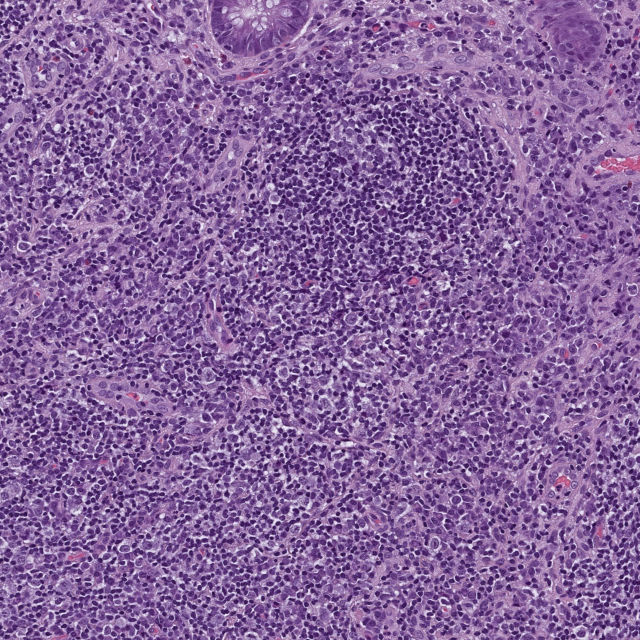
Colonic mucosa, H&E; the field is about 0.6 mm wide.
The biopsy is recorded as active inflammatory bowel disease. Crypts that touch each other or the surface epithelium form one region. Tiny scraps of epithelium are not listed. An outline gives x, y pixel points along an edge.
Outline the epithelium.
211,27 223,49 240,58 255,57 293,39 308,21 314,1 213,0
533,0 539,23 560,59 573,66 586,66 598,56 605,35 584,0
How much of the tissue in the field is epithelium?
Under 5%.